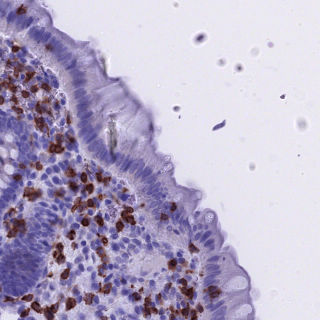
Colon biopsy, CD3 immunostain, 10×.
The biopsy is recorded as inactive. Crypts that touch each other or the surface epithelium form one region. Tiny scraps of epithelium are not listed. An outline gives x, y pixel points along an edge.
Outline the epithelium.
(18, 115) (0, 115) (0, 221) (37, 159) (32, 129)
(0, 0) (0, 30) (58, 72) (86, 151) (130, 183) (157, 234) (199, 258) (205, 319) (257, 319) (249, 273) (216, 212) (178, 182) (174, 163) (158, 149) (153, 114) (108, 74) (94, 49) (58, 28) (39, 0)
(49, 205) (40, 204) (33, 208) (19, 224) (12, 242) (2, 253) (0, 293) (5, 298) (19, 298) (32, 290) (48, 265) (61, 224) (56, 211)
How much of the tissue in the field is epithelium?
About 45%.